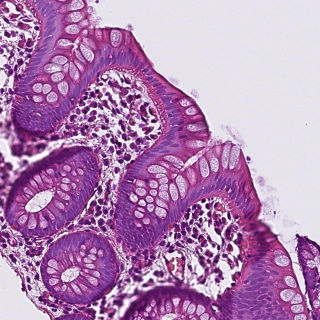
Colon biopsy, H&E, 10×.
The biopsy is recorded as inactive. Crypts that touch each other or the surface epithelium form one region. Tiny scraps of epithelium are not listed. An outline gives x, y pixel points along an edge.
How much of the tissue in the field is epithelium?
About 60%.
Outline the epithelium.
(21, 0) (38, 22) (39, 39) (14, 81) (16, 133) (31, 141) (44, 138) (103, 73) (130, 74) (156, 106) (162, 132) (119, 183) (119, 240) (128, 249) (147, 250) (198, 201) (220, 199) (248, 242) (239, 280) (218, 298) (186, 286) (158, 286) (121, 319) (319, 319) (319, 244) (301, 237) (292, 257) (259, 217) (264, 205) (246, 158) (231, 142) (213, 138) (195, 100) (154, 67) (129, 31) (100, 26) (86, 0)
(92, 149) (63, 147) (24, 171) (6, 196) (9, 225) (25, 237) (45, 238) (73, 221) (99, 184) (102, 170)
(104, 236) (79, 231) (60, 238) (48, 249) (41, 261) (40, 274) (54, 301) (64, 306) (85, 306) (97, 302) (112, 290) (120, 272) (120, 262)